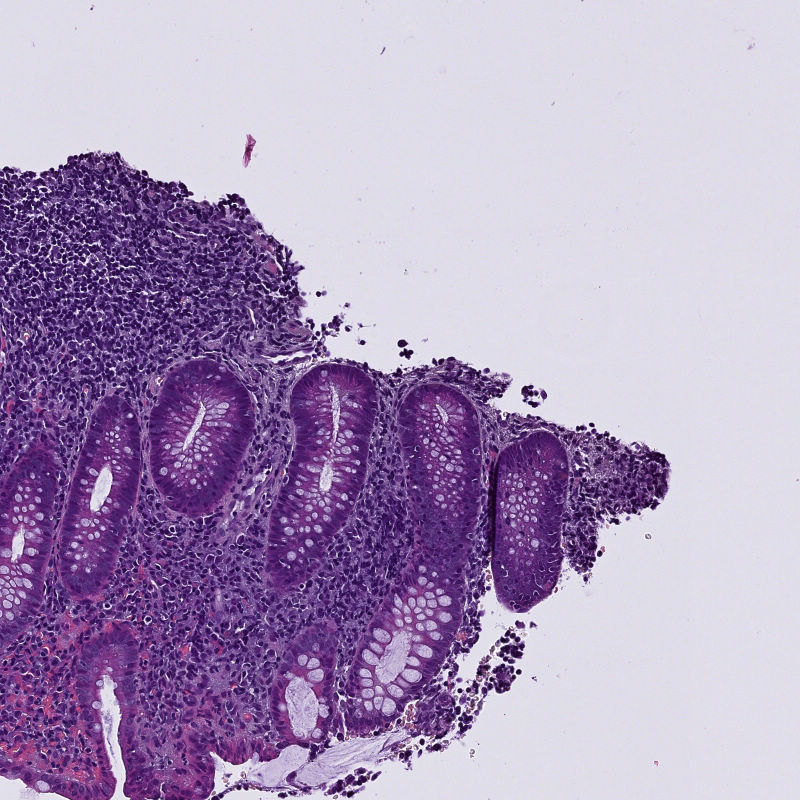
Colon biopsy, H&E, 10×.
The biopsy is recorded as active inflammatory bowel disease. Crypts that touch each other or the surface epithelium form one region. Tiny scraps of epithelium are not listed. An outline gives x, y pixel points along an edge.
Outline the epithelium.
471,402 452,386 431,383 413,390 400,407 399,435 419,520 419,546 359,644 343,701 335,690 339,639 332,628 320,624 289,647 270,689 275,742 248,737 226,741 203,729 188,739 186,767 163,775 148,760 138,735 138,644 131,630 115,625 84,645 72,669 79,720 93,746 94,766 82,775 53,775 0,758 0,775 20,780 39,794 110,799 118,779 104,724 101,691 107,682 120,709 123,791 130,799 203,799 214,787 220,762 270,762 290,746 318,752 343,732 357,735 394,722 438,673 463,615 466,567 482,490 481,427
208,359 168,376 148,425 151,475 170,507 186,515 203,514 226,496 256,426 239,378
354,366 319,365 290,397 295,451 271,513 267,569 280,589 320,567 366,479 379,397
44,447 26,453 0,493 0,654 32,623 44,597 57,463
118,396 90,421 61,526 59,574 76,597 98,594 110,578 140,480 139,417; excluding 106,469 111,475 111,485 109,492 103,502 98,506 96,510 94,510 91,507 91,500 96,488 97,481 102,471
548,432 507,447 489,472 486,539 494,588 515,613 544,600 563,566 570,462 565,447
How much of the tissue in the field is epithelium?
About 35%.